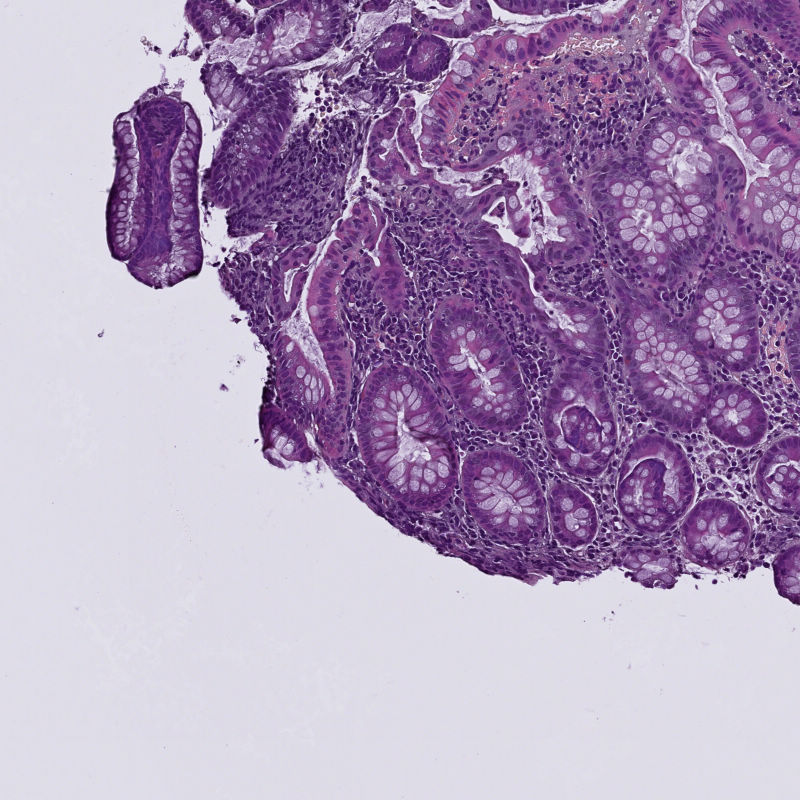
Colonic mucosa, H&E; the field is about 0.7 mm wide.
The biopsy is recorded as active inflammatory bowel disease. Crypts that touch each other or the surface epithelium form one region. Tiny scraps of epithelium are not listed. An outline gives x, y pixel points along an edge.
Epithelium makes up about 60% of the tissue, in 13 regions, 5 cut by the border.
Epithelium:
167,96 144,102 133,124 121,119 115,125 115,177 106,206 111,254 137,280 158,289 196,276 205,257 199,202 204,132 190,106
340,0 244,0 260,9 274,6 259,18 227,0 187,1 185,15 203,40 241,41 248,49 241,72 228,60 201,71 208,98 231,114 203,178 217,206 236,203 281,148 297,104 292,68 335,47 344,22
795,0 705,0 689,31 684,0 628,0 616,11 587,14 569,11 610,0 434,0 451,14 413,8 407,24 388,27 371,47 382,71 418,82 446,74 421,110 380,79 347,93 383,113 367,148 371,176 433,194 562,358 542,424 549,450 573,475 605,470 618,426 604,378 603,317 593,304 545,286 545,271 583,259 593,236 558,154 543,84 529,77 517,87 498,134 470,159 457,161 447,150 454,123 491,69 637,29 671,103 645,123 628,152 593,167 588,195 612,241 655,285 695,271 720,225 742,245 799,269 799,136 779,125 731,44 735,32 755,31 799,62; excluding 437,170 443,167 448,167 457,172 468,175 476,174 492,166 505,164 510,161 518,161 532,168 539,179 539,184 542,189 541,198 548,206 554,219 552,222 547,224 547,227 556,235 556,237 551,238 538,234 535,237 535,244 529,252 524,252 522,250 526,240 532,233 531,219 523,206 520,196 520,184 518,182 504,177 498,184 473,192 462,184 453,185 450,183 442,183 437,178
372,200 352,208 312,274 315,245 291,250 270,272 272,316 261,323 262,343 285,408 265,405 258,425 263,455 276,467 335,458 344,451 351,365 338,321 342,271 359,252 371,250 378,261 376,289 391,307 402,302 403,270 392,243 381,236 385,220; excluding 304,291 307,292 304,308 308,316 313,335 322,354 324,362 323,367 315,364 305,354 299,342 293,338 283,326 283,324 300,306
369,378 359,403 357,437 366,465 393,498 420,511 434,510 449,498 461,475 469,511 495,538 527,543 541,533 549,515 551,530 561,543 577,548 593,540 597,512 579,489 556,484 546,500 535,474 501,450 477,452 461,468 449,425 425,381 401,365 381,367
453,299 436,313 430,336 432,354 456,403 469,419 495,430 512,430 527,416 529,403 508,342 473,306
621,279 615,291 622,351 641,406 678,430 707,429 743,448 757,444 768,427 763,405 711,369 745,372 760,353 759,312 737,269 725,259 710,262 684,316
799,311 788,326 784,342 784,351 791,373 799,389
647,435 629,447 622,461 616,499 621,513 635,529 655,535 668,530 686,512 696,482 679,445 662,435
706,498 682,526 682,544 688,557 714,570 744,561 752,546 749,524 729,501
788,436 774,443 761,460 756,474 757,492 773,510 799,516 799,436
623,548 623,567 632,580 646,588 672,588 682,572 681,560 669,549 647,542 628,543
798,544 786,549 777,557 773,566 774,583 779,594 799,606